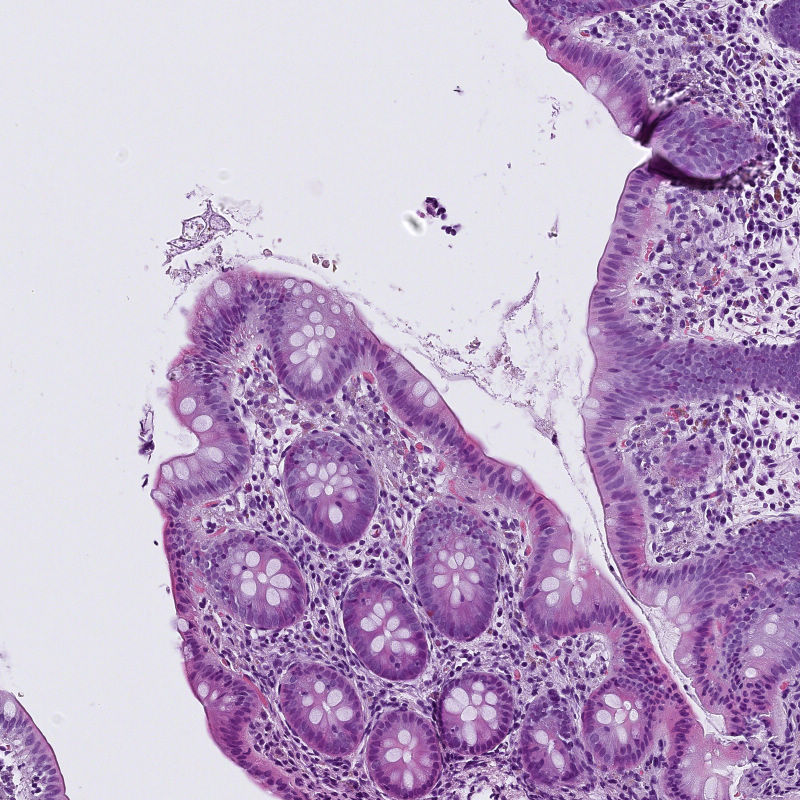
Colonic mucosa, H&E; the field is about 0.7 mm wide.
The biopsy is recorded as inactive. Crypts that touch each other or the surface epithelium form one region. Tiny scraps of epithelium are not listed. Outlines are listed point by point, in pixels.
Epithelium:
(665, 0) (508, 0) (548, 57) (607, 109) (625, 135) (652, 149) (625, 184) (587, 305) (594, 369) (582, 415) (584, 453) (621, 578) (639, 603) (660, 609) (679, 631) (674, 660) (702, 708) (723, 719) (728, 739) (705, 734) (646, 625) (610, 579) (574, 552) (557, 504) (523, 468) (489, 455) (431, 381) (382, 341) (352, 302) (306, 278) (238, 268) (197, 298) (188, 343) (169, 367) (170, 408) (198, 446) (158, 468) (150, 497) (164, 520) (187, 682) (221, 752) (277, 799) (305, 798) (252, 749) (248, 729) (261, 694) (225, 668) (201, 638) (197, 600) (208, 596) (246, 624) (280, 630) (302, 617) (307, 588) (295, 561) (258, 533) (215, 536) (190, 527) (193, 510) (235, 489) (252, 463) (232, 397) (235, 362) (250, 338) (265, 342) (280, 382) (306, 403) (335, 395) (353, 374) (372, 373) (396, 415) (448, 463) (451, 476) (421, 512) (412, 542) (419, 596) (443, 634) (459, 642) (477, 638) (494, 613) (501, 549) (479, 500) (490, 497) (527, 523) (531, 555) (520, 607) (528, 625) (553, 638) (601, 635) (609, 649) (609, 674) (581, 716) (583, 739) (599, 762) (620, 772) (638, 765) (666, 728) (662, 782) (668, 796) (733, 799) (731, 775) (715, 768) (748, 762) (773, 732) (780, 688) (799, 668) (799, 577) (768, 578) (799, 566) (799, 516) (760, 520) (716, 555) (656, 565) (647, 557) (640, 490) (620, 449) (626, 426) (645, 405) (695, 403) (737, 390) (777, 391) (799, 401) (799, 342) (743, 347) (662, 339) (630, 307) (629, 283) (643, 258) (662, 183) (724, 178) (760, 145) (741, 123) (652, 103) (639, 63) (573, 31) (595, 16)
(785, 0) (770, 12) (769, 29) (777, 41) (799, 53) (799, 0)
(308, 435) (298, 439) (285, 457) (282, 482) (288, 504) (322, 541) (336, 547) (357, 541) (378, 503) (373, 470) (338, 436)
(712, 444) (702, 439) (681, 443) (664, 457) (664, 469) (671, 479) (680, 483) (705, 482) (717, 460)
(363, 579) (349, 592) (343, 606) (348, 640) (361, 661) (378, 676) (395, 682) (418, 677) (430, 655) (419, 619) (395, 584) (380, 578)
(0, 688) (0, 740) (24, 758) (34, 799) (70, 799) (52, 747) (17, 698)
(298, 662) (280, 686) (284, 716) (297, 735) (324, 754) (338, 757) (353, 753) (364, 727) (363, 706) (355, 688) (327, 666)
(500, 678) (469, 672) (449, 681) (434, 706) (437, 730) (405, 709) (379, 720) (366, 751) (367, 766) (378, 785) (398, 799) (427, 794) (442, 771) (440, 739) (469, 756) (495, 748) (507, 736) (515, 713) (512, 693)
(555, 691) (549, 691) (531, 706) (519, 740) (527, 771) (548, 787) (573, 783) (589, 771) (568, 709)
Epithelium makes up about 55% of the tissue, in 9 regions, 4 cut by the border.